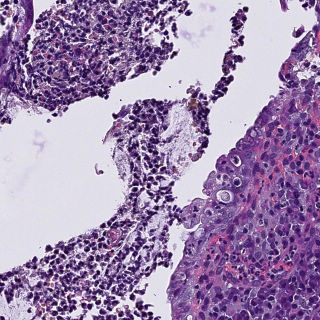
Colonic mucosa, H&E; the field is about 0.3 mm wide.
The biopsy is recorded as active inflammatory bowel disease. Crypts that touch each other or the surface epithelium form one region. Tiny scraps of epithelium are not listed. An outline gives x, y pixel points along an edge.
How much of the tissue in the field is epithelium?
About 10%.
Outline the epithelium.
11,24 8,24 5,27 0,37 0,95 9,79 9,76 7,74 1,73 0,69 5,60 7,49 13,39 14,32
34,0 20,0 20,5 25,13 17,21 17,24 21,27 19,32 21,37 29,34 34,22
266,108 236,146 218,160 206,182 209,197 201,211 190,220 190,232 183,257 171,276 167,289 171,319 200,319 189,282 205,242 232,217 244,214 240,207 241,197 248,185 253,160 263,145 271,113